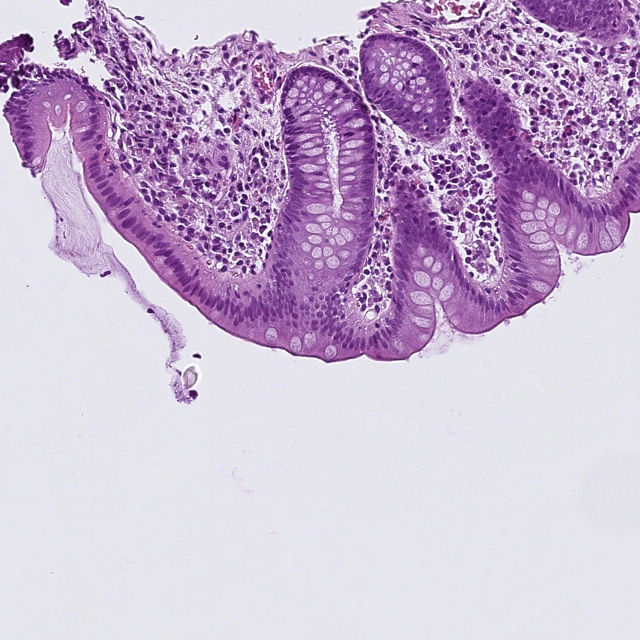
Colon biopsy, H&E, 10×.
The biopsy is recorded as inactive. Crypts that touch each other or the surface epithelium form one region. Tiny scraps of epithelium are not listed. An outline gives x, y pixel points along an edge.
Epithelium:
0,45 0,90 15,89 4,112 23,165 41,172 52,130 67,128 89,193 165,284 234,337 297,357 404,360 432,341 441,317 465,334 489,331 553,292 561,247 582,256 613,251 639,213 639,145 608,191 583,195 533,150 508,96 479,80 464,106 496,172 501,278 493,286 471,280 427,201 401,189 395,289 388,309 370,320 352,309 350,294 373,236 375,134 365,103 341,78 315,66 287,75 279,105 290,190 261,273 228,279 147,211 110,152 107,111 87,79 26,64 34,50 27,33
370,36 359,53 367,96 407,134 429,144 442,140 453,99 438,56 426,44 393,32
517,0 547,25 603,44 620,40 628,32 628,22 616,0
Epithelium makes up about 45% of the tissue, in 3 regions, 2 cut by the border.